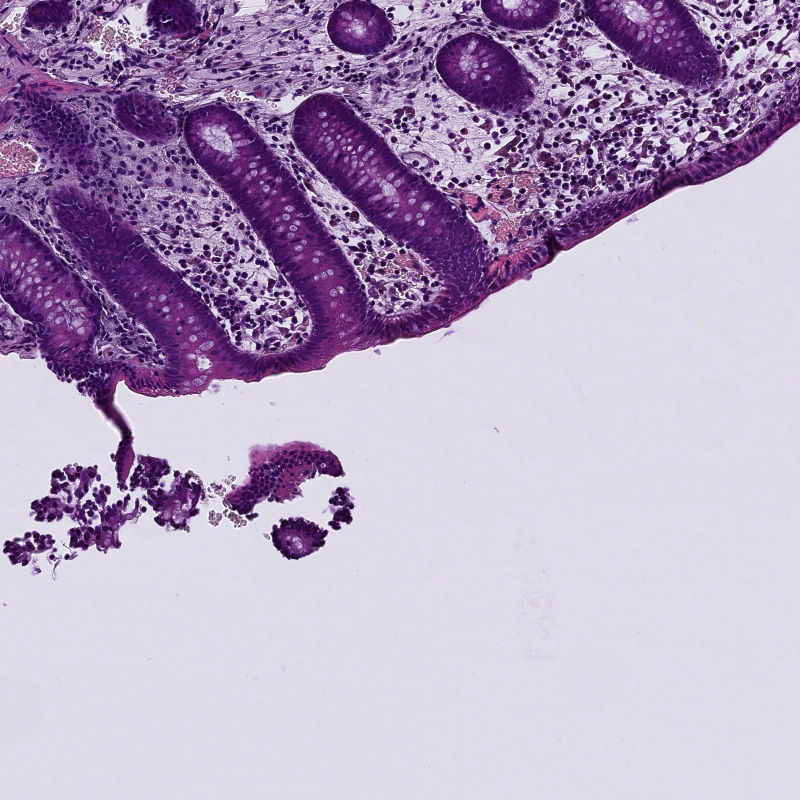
Colonic mucosa, H&E; the field is about 0.7 mm wide.
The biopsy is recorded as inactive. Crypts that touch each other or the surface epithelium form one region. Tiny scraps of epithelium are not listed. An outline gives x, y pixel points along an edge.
Epithelium:
(799, 78) (744, 137) (706, 151) (672, 176) (576, 211) (541, 240) (507, 256) (494, 254) (446, 196) (407, 167) (342, 100) (327, 93) (309, 98) (295, 111) (292, 124) (299, 150) (370, 222) (425, 259) (441, 282) (431, 303) (392, 316) (371, 305) (340, 246) (293, 176) (251, 125) (219, 103) (193, 109) (184, 123) (184, 139) (193, 156) (243, 213) (308, 306) (311, 332) (303, 343) (286, 352) (260, 355) (239, 349) (200, 296) (159, 260) (138, 233) (70, 184) (52, 192) (54, 216) (110, 295) (161, 346) (164, 364) (143, 367) (129, 360) (97, 357) (95, 340) (103, 315) (98, 297) (38, 234) (16, 216) (1, 211) (0, 292) (32, 324) (47, 366) (63, 381) (76, 380) (77, 389) (93, 398) (119, 432) (114, 456) (118, 482) (124, 484) (130, 478) (133, 489) (146, 489) (157, 523) (179, 529) (196, 514) (199, 497) (204, 497) (201, 484) (189, 484) (192, 475) (187, 473) (171, 491) (156, 491) (159, 479) (170, 469) (166, 462) (142, 457) (131, 472) (136, 456) (134, 441) (115, 404) (120, 382) (148, 397) (189, 396) (205, 391) (213, 381) (256, 383) (284, 373) (307, 373) (342, 353) (417, 339) (446, 328) (492, 293) (529, 278) (560, 253) (677, 189) (713, 181) (759, 157) (799, 123)
(23, 87) (7, 107) (11, 116) (77, 171) (88, 176) (96, 173) (95, 148) (83, 118) (45, 82) (34, 81)
(29, 8) (26, 20) (32, 27) (59, 31) (74, 15) (70, 0) (40, 1)
(116, 101) (115, 114) (128, 132) (155, 142) (165, 142) (173, 137) (174, 123) (165, 107) (153, 96) (132, 92)
(148, 6) (149, 25) (165, 36) (188, 36) (198, 25) (197, 10) (189, 0) (154, 0)
(343, 3) (331, 15) (328, 24) (332, 42) (345, 52) (360, 56) (374, 56) (381, 52) (393, 34) (385, 13) (368, 0)
(439, 52) (436, 67) (447, 86) (481, 108) (512, 113) (525, 108) (533, 98) (524, 66) (489, 36) (474, 32) (461, 35)
(482, 0) (488, 19) (522, 32) (543, 29) (556, 18) (560, 0)
(583, 0) (596, 26) (637, 66) (695, 89) (719, 81) (716, 50) (680, 0)
(144, 507) (137, 501) (133, 509) (129, 511) (128, 507) (131, 501) (129, 496) (120, 499) (112, 505) (103, 505) (99, 513) (101, 522) (98, 526) (94, 527) (91, 521) (86, 518) (80, 527) (70, 531) (71, 546) (82, 550) (95, 546) (104, 553) (112, 549) (120, 549) (122, 546) (120, 539) (121, 528) (128, 522) (137, 520) (145, 512)
(339, 461) (330, 452) (304, 442) (255, 450) (250, 456) (248, 477) (231, 496) (231, 503) (241, 513) (248, 514) (262, 501) (283, 500) (307, 478) (340, 475)
(285, 520) (272, 533) (272, 540) (286, 558) (304, 558) (324, 544) (325, 533) (314, 523) (301, 518)
Epithelium makes up about 40% of the tissue, in 12 regions, 6 cut by the border.